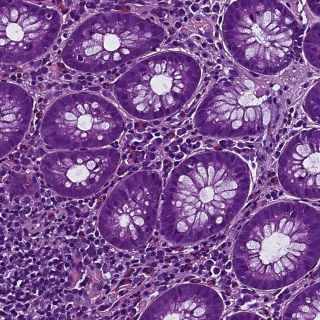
Colonic mucosa, H&E; the field is about 0.3 mm wide.
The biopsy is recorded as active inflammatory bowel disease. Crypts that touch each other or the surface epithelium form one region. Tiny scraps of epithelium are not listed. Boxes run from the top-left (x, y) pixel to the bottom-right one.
Epithelium:
(0, 81) to (33, 158)
(0, 0) to (61, 65)
(42, 92) to (124, 199)
(62, 12) to (164, 74)
(115, 51) to (202, 121)
(195, 73) to (281, 139)
(222, 0) to (302, 76)
(304, 83) to (319, 124)
(304, 22) to (319, 69)
(4, 171) to (43, 198)
(98, 150) to (252, 250)
(232, 201) to (319, 291)
(277, 129) to (319, 199)
(140, 283) to (224, 319)
(283, 283) to (319, 319)
Epithelium makes up about 50% of the tissue, in 15 regions, 9 cut by the border.